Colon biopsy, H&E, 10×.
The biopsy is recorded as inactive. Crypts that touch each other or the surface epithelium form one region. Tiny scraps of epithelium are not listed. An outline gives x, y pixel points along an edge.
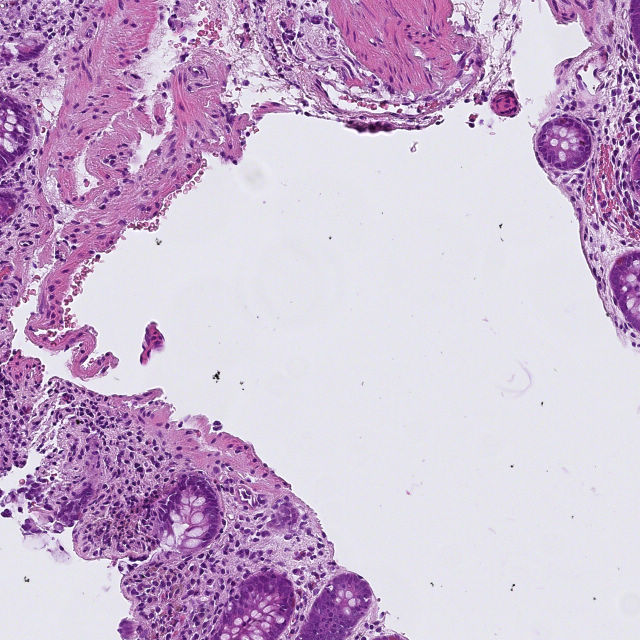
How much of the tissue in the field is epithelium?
About 10%.
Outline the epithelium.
0,92 1,175 29,151 34,139 35,118 22,102
44,45 39,38 32,36 28,45 22,45 16,51 1,46 0,63 4,66 11,67 35,59 42,53
563,116 555,118 542,127 536,139 536,147 539,155 547,164 559,170 572,171 588,160 593,149 593,140 586,127 578,120
8,192 0,192 0,226 3,225 17,210 16,200 14,196
616,260 610,273 610,285 626,320 639,333 639,250
89,483 79,486 62,502 52,525 54,530 60,531 70,527 79,517 92,493 92,486
197,473 181,473 177,476 175,484 167,492 167,499 161,504 155,525 155,533 161,543 184,558 205,549 215,538 222,522 221,505 216,492
291,502 284,501 274,508 269,518 269,524 272,528 289,529 299,522 300,513
292,584 273,571 249,578 239,587 209,639 277,639 295,610
368,583 354,573 336,576 313,604 299,639 345,639 372,603 373,593